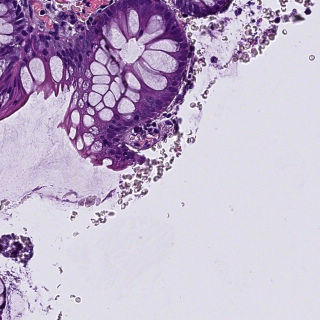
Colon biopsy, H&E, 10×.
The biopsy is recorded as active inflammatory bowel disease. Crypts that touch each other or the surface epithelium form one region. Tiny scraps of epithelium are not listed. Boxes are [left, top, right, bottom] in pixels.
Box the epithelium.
[0, 0, 193, 171]
[172, 0, 233, 18]
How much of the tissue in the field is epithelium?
About 45%.